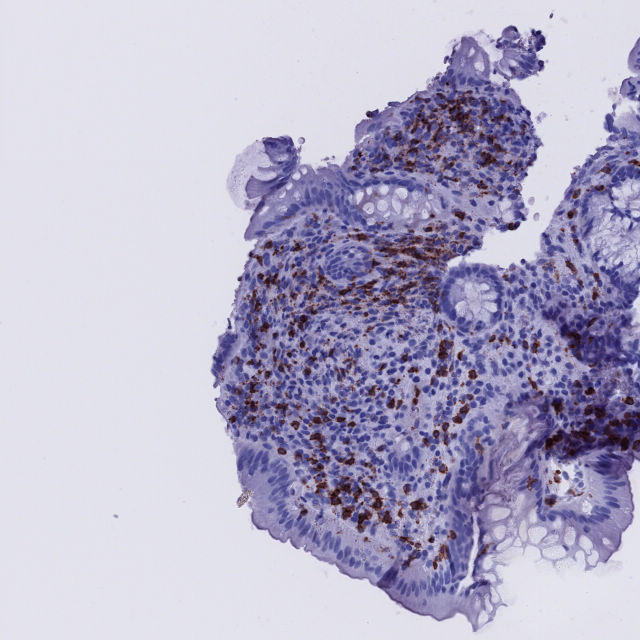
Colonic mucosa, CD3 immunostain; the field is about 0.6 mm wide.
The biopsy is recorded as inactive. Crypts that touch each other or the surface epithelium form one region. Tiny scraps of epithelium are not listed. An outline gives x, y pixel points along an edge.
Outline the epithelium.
545,38 540,30 532,29 526,38 516,27 509,26 496,45 500,57 493,62 476,40 465,37 450,55 439,82 451,88 481,88 491,85 494,78 503,82 526,79 543,67 538,51 545,44
603,116 602,129 608,135 639,144 639,120 636,118 632,107 630,106 628,111 619,116 614,111 608,112
639,38 629,52 627,59 630,75 623,79 620,87 620,93 623,96 639,103
247,152 251,170 244,184 249,214 245,241 262,239 312,211 332,212 374,232 416,231 457,211 445,193 425,182 360,178 335,163 303,162 302,145 287,133 264,136
371,252 361,244 349,241 329,253 326,272 332,280 352,280 360,277 369,269
630,164 585,192 579,229 593,264 632,304 639,297 639,168
464,263 448,274 441,286 440,304 445,315 463,331 481,332 500,320 505,285 491,266
632,307 611,325 606,350 609,359 639,392 639,313
639,437 626,450 601,452 587,462 583,501 550,506 541,455 558,428 538,395 517,396 500,420 493,446 463,457 451,491 449,536 422,565 404,561 380,542 306,508 290,466 265,447 233,444 242,491 236,503 246,504 250,523 273,539 303,549 352,579 367,580 411,613 438,622 461,614 478,634 493,623 500,607 511,604 499,590 504,585 499,568 523,556 528,547 559,567 580,560 584,572 604,569 633,519 629,473 639,464
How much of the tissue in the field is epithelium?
About 35%.